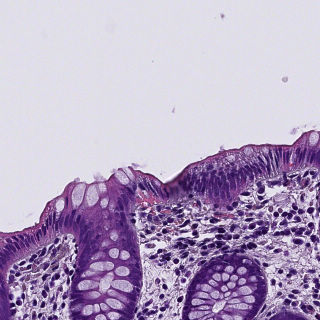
Colon biopsy, H&E, 10×.
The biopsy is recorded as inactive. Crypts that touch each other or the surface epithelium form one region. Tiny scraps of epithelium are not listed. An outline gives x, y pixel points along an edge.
Epithelium:
319,130 305,132 290,144 250,144 224,150 190,164 166,181 121,168 107,179 70,183 46,205 34,224 20,230 0,230 0,319 16,319 7,285 9,269 61,239 71,240 77,248 69,318 133,319 144,277 132,216 140,205 200,200 219,206 261,180 312,170 319,177 319,211
263,270 244,255 212,259 190,282 181,319 255,319 268,292
Epithelium makes up about 50% of the tissue, in 2 regions, 2 cut by the border.